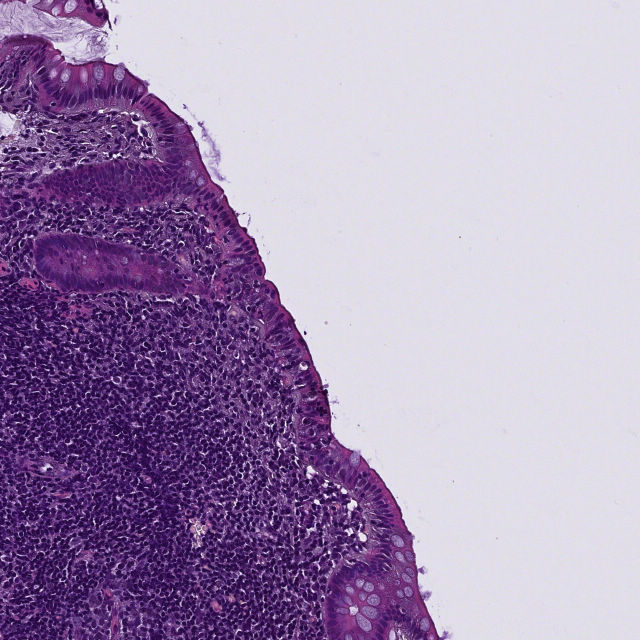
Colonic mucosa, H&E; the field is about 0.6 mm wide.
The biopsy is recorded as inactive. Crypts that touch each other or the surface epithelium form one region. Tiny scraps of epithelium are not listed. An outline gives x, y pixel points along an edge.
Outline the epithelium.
(4, 38) (0, 41) (0, 90) (16, 88) (31, 77) (46, 106) (64, 112) (113, 109) (136, 113) (154, 136) (148, 158) (57, 170) (43, 180) (44, 191) (62, 200) (122, 208) (183, 202) (214, 230) (223, 249) (223, 282) (260, 321) (267, 343) (294, 384) (298, 396) (295, 427) (303, 456) (314, 469) (348, 491) (365, 517) (362, 553) (354, 563) (343, 565) (335, 573) (328, 588) (325, 625) (329, 638) (443, 639) (420, 590) (414, 539) (400, 507) (367, 461) (335, 437) (329, 398) (309, 347) (278, 290) (266, 277) (255, 241) (222, 188) (211, 178) (190, 127) (119, 62) (97, 58) (73, 63) (41, 35)
(0, 0) (0, 6) (31, 4) (57, 19) (81, 21) (96, 29) (111, 25) (109, 12) (96, 0)
(35, 245) (34, 263) (40, 274) (70, 292) (131, 290) (177, 296) (189, 286) (180, 266) (124, 244) (77, 234) (50, 234)
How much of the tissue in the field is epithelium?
About 25%.